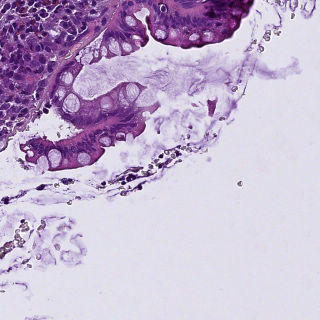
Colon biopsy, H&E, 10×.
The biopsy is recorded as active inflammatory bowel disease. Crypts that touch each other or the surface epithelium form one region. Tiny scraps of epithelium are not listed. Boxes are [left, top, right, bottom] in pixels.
Epithelium makes up about 30% of the tissue, in 2 regions, 1 cut by the border.
Epithelium:
[20, 49, 147, 173]
[89, 0, 255, 64]